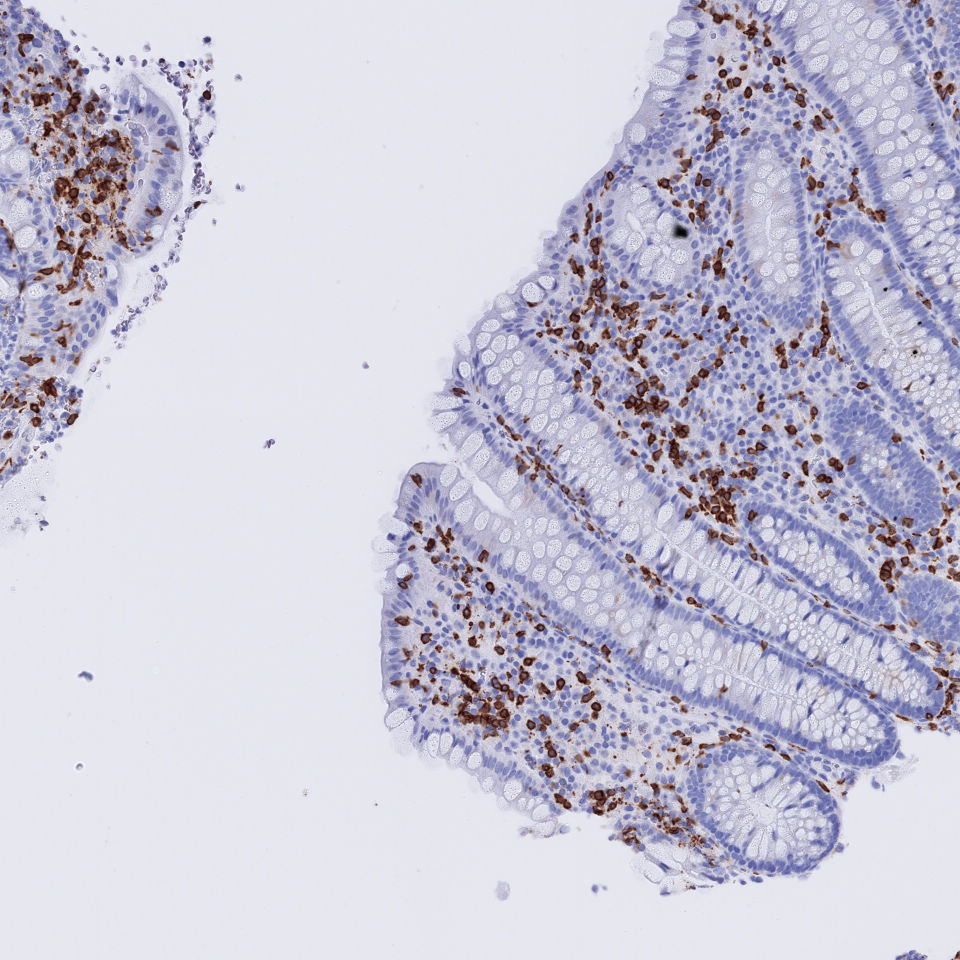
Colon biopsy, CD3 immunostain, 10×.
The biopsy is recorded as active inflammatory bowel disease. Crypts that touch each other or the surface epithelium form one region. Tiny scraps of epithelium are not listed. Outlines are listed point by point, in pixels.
Epithelium makes up about 55% of the tissue, in 10 regions, 7 cut by the border.
Epithelium:
135,74 119,82 113,100 120,112 146,129 150,169 129,228 101,258 101,289 88,299 69,302 52,264 43,202 27,183 30,137 14,120 0,120 0,277 8,292 5,295 0,288 0,315 20,305 24,334 9,366 15,377 77,377 86,352 119,305 124,265 163,242 182,204 186,149 181,126 165,97
712,0 680,0 668,24 688,30 663,43 662,74 610,159 563,206 537,268 474,326 436,395 448,402 435,412 438,435 457,452 474,447 463,462 505,512 492,510 460,468 421,461 395,500 401,530 385,537 385,726 402,728 418,754 434,752 490,782 510,808 532,817 545,805 537,822 550,824 547,838 569,828 537,778 468,732 426,719 410,691 412,628 431,582 419,546 427,521 651,689 841,765 880,768 900,746 892,715 927,722 947,705 941,677 900,638 819,603 729,544 639,459 534,324 561,290 598,203 604,247 640,289 683,297 700,282 704,249 649,172 665,168 687,137; excluding 477,398 484,398 497,410 520,440 528,444 553,470 571,497 575,499 585,510 604,536 644,566 651,569 663,581 687,595 707,610 708,613 706,614 695,610 688,605 673,601 664,594 649,589 636,578 631,570 607,549 605,544 590,537 579,526 576,519 565,505 540,480 538,474 528,462 519,454 512,451 497,436 492,427 478,412 476,407
732,0 835,117 878,220 959,340 959,166 895,0
933,0 943,48 958,78 959,97 959,0
755,131 736,151 732,231 757,304 785,331 806,331 821,286 859,367 959,481 959,351 869,223 838,224 816,270 803,165 775,130
30,422 27,423 19,432 12,448 10,458 0,471 0,490 4,488 5,485 13,477 20,474 22,468 28,464 30,459 33,458 33,455 30,453 32,449 30,443 36,436 36,427
743,506 743,527 754,545 807,589 873,623 894,622 899,609 908,626 932,645 959,642 959,589 951,581 912,576 899,592 898,609 869,564 833,533 760,499
829,407 824,416 829,444 867,500 906,529 937,526 946,513 941,483 905,436 857,399
700,756 684,782 685,798 697,823 737,867 756,875 803,876 834,853 841,808 817,780 751,744 728,743
618,835 623,845 643,854 665,876 687,874 720,885 732,877 718,861 647,823 627,825